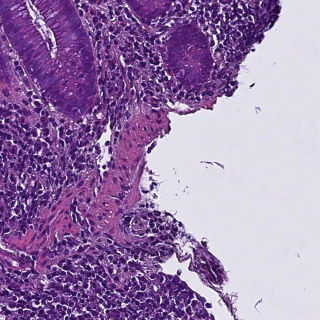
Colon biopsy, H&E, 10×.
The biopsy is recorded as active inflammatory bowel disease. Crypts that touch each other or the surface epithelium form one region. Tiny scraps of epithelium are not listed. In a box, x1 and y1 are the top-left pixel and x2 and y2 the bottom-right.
Epithelium:
x1=0 y1=34 x2=14 y2=86
x1=0 y1=0 x2=98 y2=119
x1=125 y1=0 x2=175 y2=21
x1=166 y1=23 x2=213 y2=87
Epithelium makes up about 15% of the tissue, in 4 regions, 3 cut by the border.